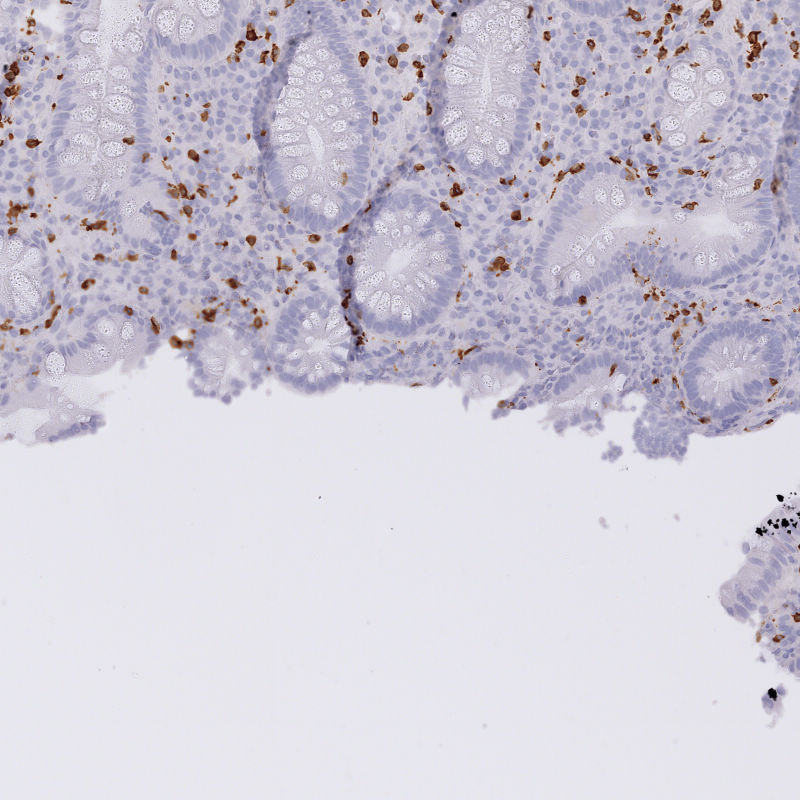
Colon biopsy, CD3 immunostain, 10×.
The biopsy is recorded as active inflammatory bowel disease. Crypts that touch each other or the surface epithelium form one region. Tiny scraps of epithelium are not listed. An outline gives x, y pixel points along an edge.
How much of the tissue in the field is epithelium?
About 50%.
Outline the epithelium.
49,0 0,0 0,108 3,66 17,47 20,24 33,10 46,7
58,0 43,178 56,200 134,253 170,254 186,218 155,136 158,74 167,62 223,55 246,0 119,0 127,14 107,29 102,0
286,0 280,55 250,110 257,172 287,220 334,233 371,186 375,111 359,52 330,4
546,0 450,2 425,56 426,137 440,163 494,182 524,156 542,85
556,0 579,15 585,17 597,17 601,19 606,19 623,11 631,4 632,0
704,34 674,50 652,100 653,138 666,155 681,161 695,156 723,131 736,98 730,55 718,40
799,112 794,140 789,196 794,226 799,238
2,224 0,320 9,326 28,327 56,307 61,298 60,279 52,256 35,234 17,225
445,208 414,188 375,198 350,244 345,277 353,310 320,289 307,289 282,303 266,337 227,322 203,327 183,354 192,369 188,386 194,396 226,405 239,397 245,381 224,380 233,360 253,389 276,377 306,395 326,394 352,375 357,318 368,330 400,340 437,323 467,270 461,235
772,151 756,140 726,146 699,190 678,205 657,203 615,159 570,166 530,253 535,297 566,310 624,284 683,292 743,274 772,245 779,213
159,331 138,309 113,303 91,312 78,337 37,344 17,385 0,381 0,419 22,409 45,413 47,419 35,431 35,438 50,445 95,435 106,424 104,414 71,396 67,380 103,373 118,361 122,371 128,372 161,347
530,363 519,354 485,350 463,358 449,378 453,385 464,390 462,399 467,405 473,399 499,394 509,386 514,376 529,379 532,371
621,354 613,350 590,354 553,378 547,404 554,431 560,435 571,427 602,419 624,402 632,388 633,372
772,320 729,319 697,341 679,372 693,411 720,423 740,420 775,394 789,376 788,338
799,486 793,498 765,520 754,543 744,547 744,561 736,575 720,587 720,605 740,623 748,622 797,561